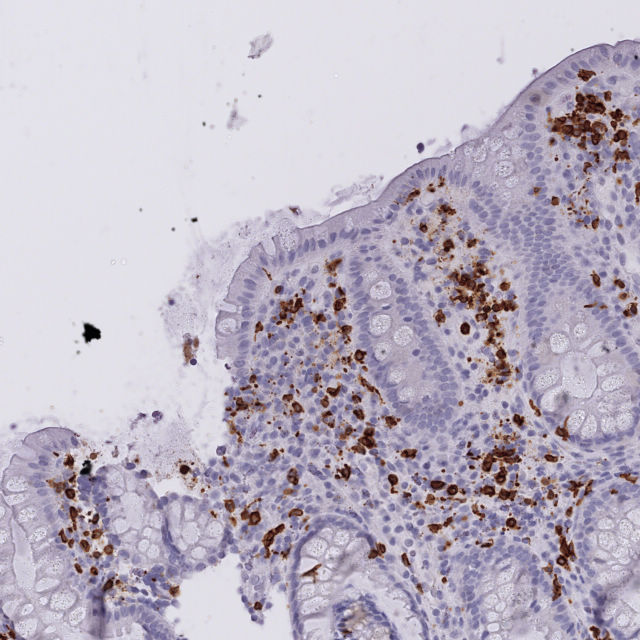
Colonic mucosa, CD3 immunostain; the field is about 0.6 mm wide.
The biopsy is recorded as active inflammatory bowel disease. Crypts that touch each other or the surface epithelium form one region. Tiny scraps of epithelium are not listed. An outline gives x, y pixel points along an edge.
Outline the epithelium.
639,39 600,42 568,55 473,137 407,167 376,198 320,223 282,222 232,275 214,319 217,358 245,382 267,287 296,266 344,255 355,347 366,373 412,434 443,432 459,414 462,385 429,307 397,260 390,231 411,204 450,195 506,259 518,284 524,385 537,416 582,451 633,439 639,351 571,247 546,117 558,96 599,74 639,78
29,433 0,469 0,620 8,637 188,639 148,602 112,606 84,575 54,471 86,440 67,426
78,478 79,497 94,510 115,558 138,570 153,593 175,592 192,575 219,566 235,545 219,505 176,491 159,495 146,469 109,462
635,479 613,482 593,495 581,510 573,533 576,564 593,603 593,621 614,639 639,639 639,482
310,525 287,576 293,639 404,639 401,629 409,627 432,639 395,557 373,534 334,514
452,556 470,639 580,639 565,590 526,546 499,539
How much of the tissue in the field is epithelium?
About 50%.